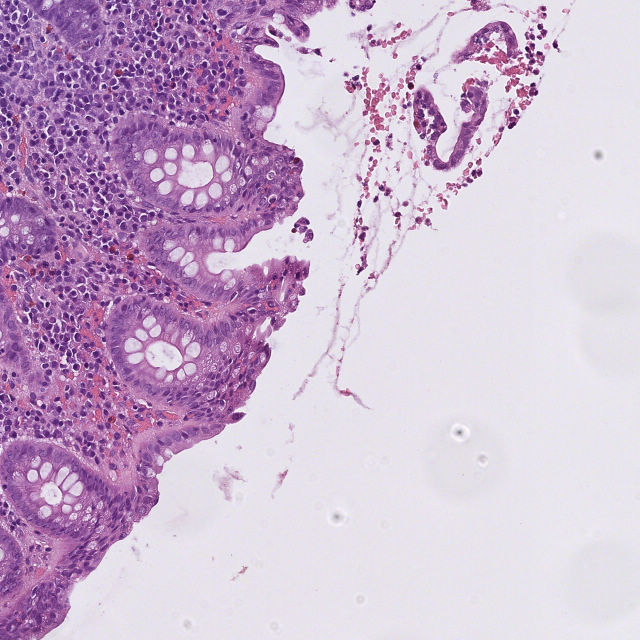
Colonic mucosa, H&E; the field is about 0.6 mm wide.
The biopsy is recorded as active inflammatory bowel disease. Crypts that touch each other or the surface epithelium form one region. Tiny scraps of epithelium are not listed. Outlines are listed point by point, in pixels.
Epithelium:
(261, 22) (251, 25) (241, 43) (251, 87) (234, 134) (180, 128) (144, 114) (124, 120) (112, 136) (112, 156) (139, 196) (171, 214) (212, 219) (163, 222) (143, 234) (141, 246) (193, 296) (224, 306) (211, 320) (198, 320) (140, 296) (112, 311) (106, 339) (121, 379) (136, 395) (180, 419) (138, 443) (128, 473) (110, 478) (51, 443) (17, 441) (2, 455) (0, 475) (9, 501) (54, 543) (50, 571) (28, 587) (20, 546) (0, 524) (0, 601) (11, 602) (0, 613) (0, 639) (39, 639) (64, 621) (76, 582) (158, 502) (158, 476) (164, 465) (231, 422) (270, 360) (267, 339) (306, 293) (303, 281) (310, 268) (290, 257) (219, 272) (208, 264) (212, 254) (242, 251) (255, 235) (296, 211) (304, 196) (303, 162) (264, 136) (276, 116) (285, 78) (276, 63) (255, 51) (260, 45) (278, 44); excluding (148, 349) (154, 343) (166, 343) (173, 346) (180, 353) (182, 362) (178, 367) (172, 370) (154, 366) (147, 358); excluding (183, 163) (188, 162) (193, 165) (198, 163) (209, 164) (212, 169) (210, 181) (197, 187) (190, 187) (180, 183) (179, 177) (184, 169)
(23, 0) (80, 51) (92, 47) (103, 32) (103, 19) (95, 0)
(277, 10) (281, 14) (284, 25) (303, 41) (308, 36) (305, 20) (324, 7) (332, 7) (337, 0) (284, 0) (278, 4)
(418, 90) (412, 96) (410, 122) (418, 133) (425, 136) (425, 157) (431, 160) (435, 167) (440, 170) (451, 169) (461, 162) (470, 148) (471, 140) (482, 122) (483, 115) (476, 111) (467, 121) (462, 123) (452, 151) (445, 161) (437, 155) (436, 145) (441, 135) (447, 130) (432, 96) (425, 90)
(0, 189) (0, 362) (15, 370) (28, 384) (38, 387) (43, 375) (25, 343) (5, 275) (7, 266) (19, 258) (49, 254) (57, 242) (58, 231) (53, 220) (36, 204) (23, 197) (9, 196)
Epithelium makes up about 40% of the tissue, in 5 regions, 4 cut by the border.